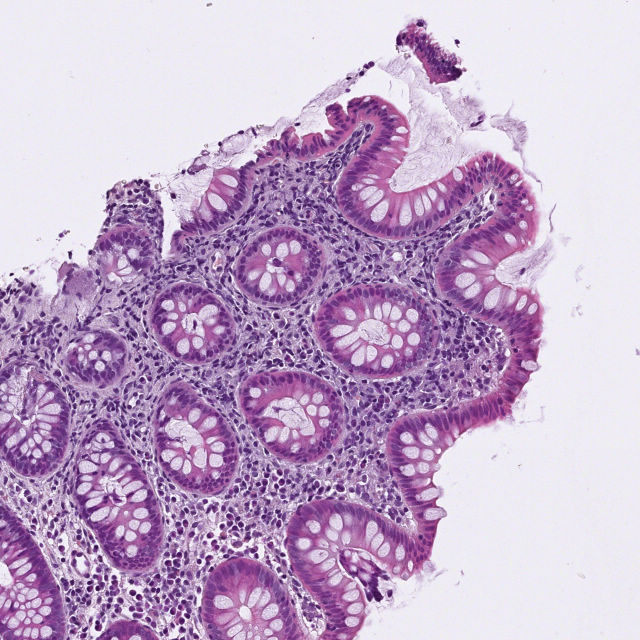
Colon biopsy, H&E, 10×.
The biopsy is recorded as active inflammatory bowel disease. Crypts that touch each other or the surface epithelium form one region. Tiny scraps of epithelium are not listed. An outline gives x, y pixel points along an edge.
Epithelium:
376,95 353,98 345,107 329,105 330,128 299,135 290,127 258,149 254,160 217,169 200,200 179,216 171,244 179,247 232,222 247,204 256,170 269,161 314,159 336,148 359,123 370,123 372,136 338,185 338,205 359,227 402,240 446,222 480,192 497,195 494,216 441,255 436,277 446,297 503,331 509,364 490,393 450,409 411,415 391,431 388,461 415,520 413,529 337,500 310,503 295,513 285,543 299,579 324,611 319,635 302,627 273,572 259,562 234,559 213,572 204,587 202,622 210,639 354,639 381,580 407,580 432,566 444,517 437,504 442,491 433,476 443,453 462,434 508,418 539,367 542,305 531,291 497,277 499,266 536,237 540,215 531,187 518,168 488,151 424,186 395,190 391,179 408,155 411,127 403,113
396,36 395,48 401,50 407,46 433,82 447,83 462,75 461,64 448,64 447,50 415,25 410,24
147,233 136,226 123,226 103,236 90,252 96,266 86,267 80,273 79,284 91,288 110,284 113,276 124,280 145,274 154,259 154,246
289,227 257,237 237,262 239,287 265,305 283,307 300,300 319,280 326,262 320,244
18,360 0,372 0,450 19,474 36,478 51,473 64,457 70,407 37,364
83,325 76,330 64,360 66,369 84,386 109,386 125,373 128,350 118,336 108,330
181,283 155,301 150,323 171,355 190,364 204,364 236,340 236,329 228,311 210,291
252,377 240,391 240,406 272,453 309,464 338,443 344,409 326,382 301,371 265,371
418,294 396,283 346,290 320,309 317,338 351,374 387,379 412,371 432,354 440,334; excluding 385,326 382,333 369,333 366,338 359,337 349,344 339,344 339,342 347,336 356,332 363,322 373,320 378,321
0,500 0,562 12,578 8,585 0,583 3,639 65,639 67,622 55,579 18,516
97,420 79,444 70,490 79,517 111,563 125,572 143,572 163,549 159,502 116,428
173,384 162,393 153,417 157,459 183,489 216,494 229,485 237,469 234,435 224,418 185,384; excluding 167,427 172,420 187,422 196,431 201,442 198,445 191,445 189,449 186,450 184,448 185,437 180,434 172,435 167,430
101,639 158,639 151,630 135,621 123,620 111,626 105,632
Epithelium makes up about 50% of the tissue, in 13 regions, 4 cut by the border.